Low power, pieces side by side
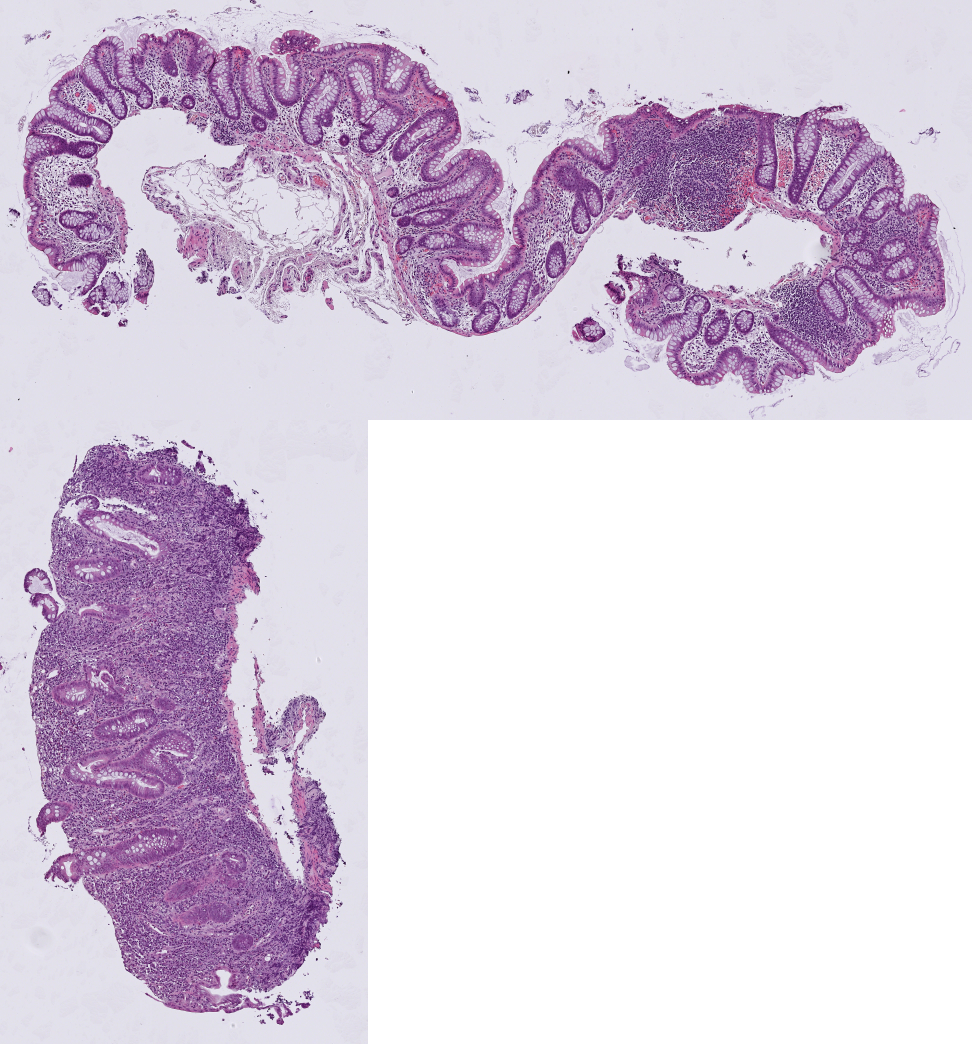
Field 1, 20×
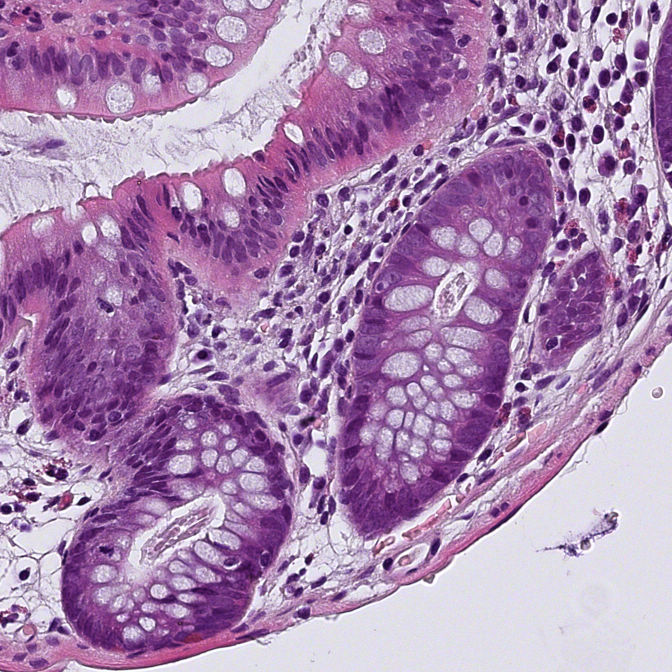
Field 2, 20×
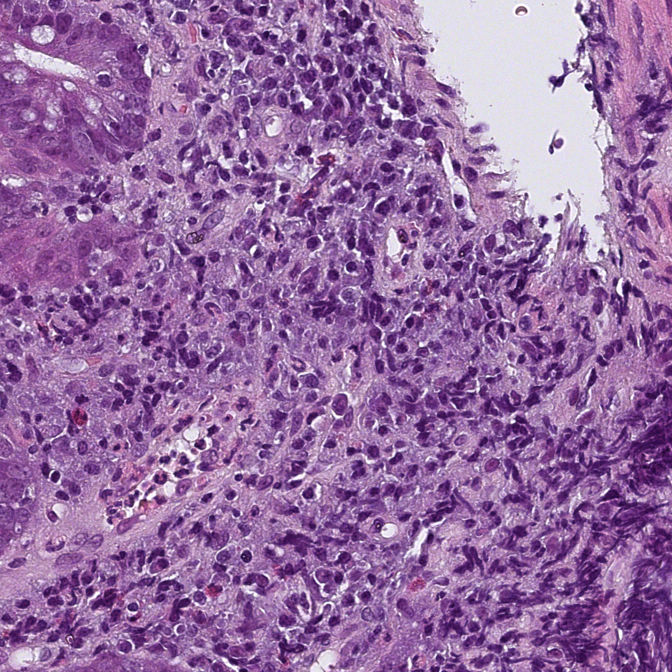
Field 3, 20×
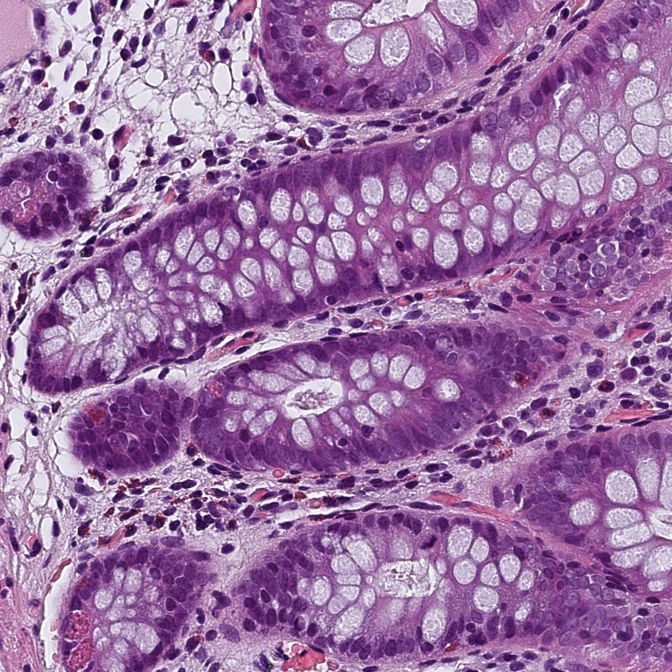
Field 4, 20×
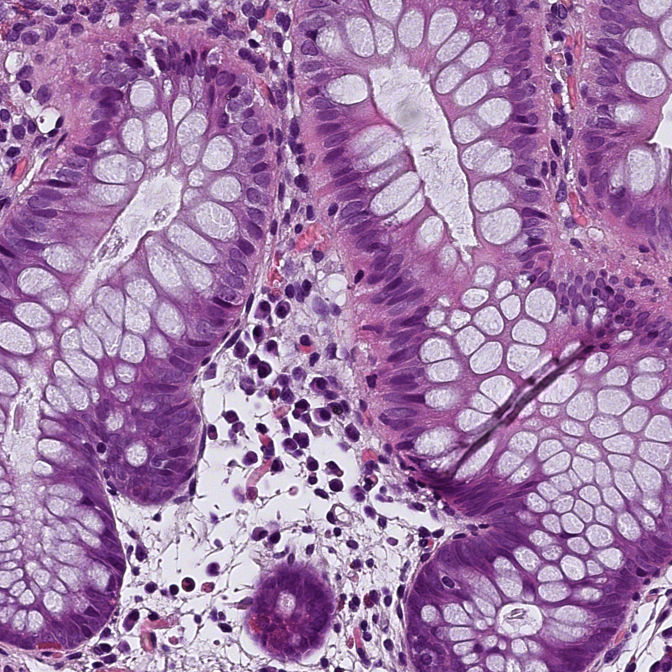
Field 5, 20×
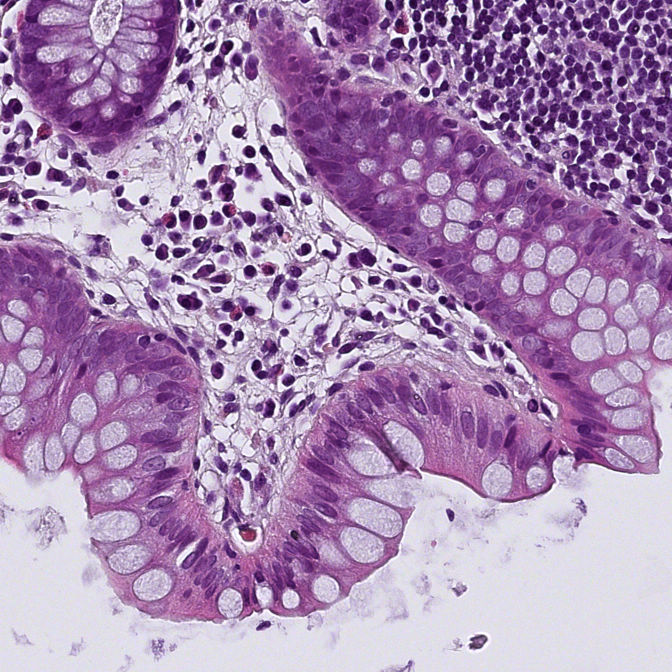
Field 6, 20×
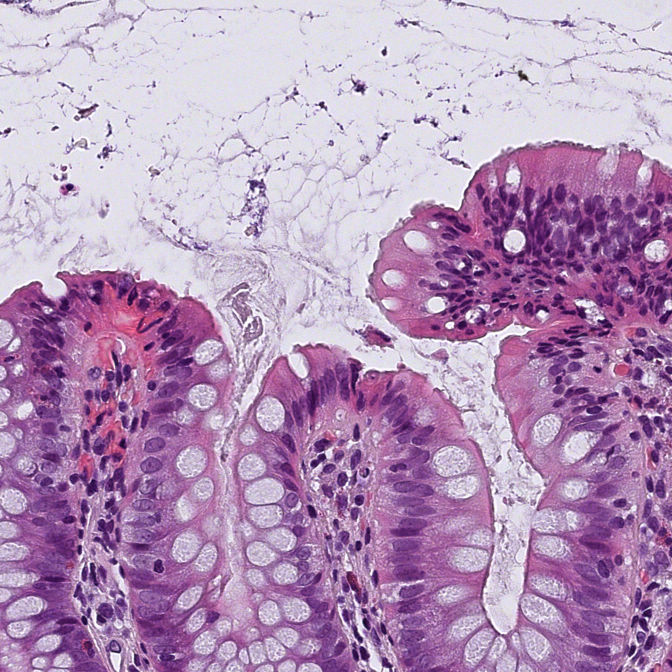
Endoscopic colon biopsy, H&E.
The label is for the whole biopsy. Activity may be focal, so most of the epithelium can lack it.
Inflammatory bowel disease, active.